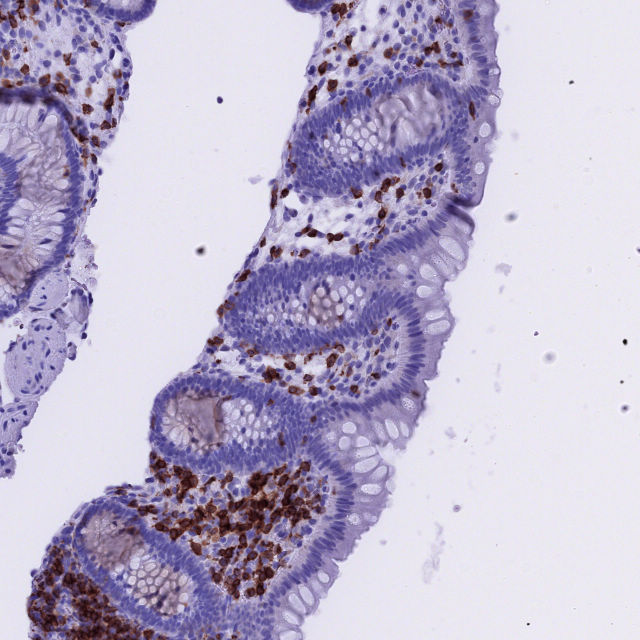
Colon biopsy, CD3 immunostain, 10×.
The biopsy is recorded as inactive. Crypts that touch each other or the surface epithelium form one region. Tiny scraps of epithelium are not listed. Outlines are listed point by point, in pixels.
Epithelium:
44,89 0,87 0,322 68,258 83,204 73,118
496,0 454,0 471,63 464,84 429,72 360,87 295,128 286,163 318,197 370,188 444,154 449,191 423,224 363,254 320,254 254,272 224,305 227,333 259,354 317,355 395,321 397,366 362,401 309,402 244,377 180,376 158,395 149,437 174,463 204,474 255,475 304,460 328,476 331,498 290,568 252,603 227,599 186,544 152,528 141,514 111,500 92,505 75,529 77,555 118,608 143,624 174,634 305,639 306,619 338,578 338,564 379,519 394,470 383,452 413,438 426,410 427,383 456,326 446,284 468,264 476,230 471,211 483,198 498,135
80,0 98,16 124,23 149,17 157,0
Epithelium makes up about 50% of the tissue, in 3 regions, 3 cut by the border.